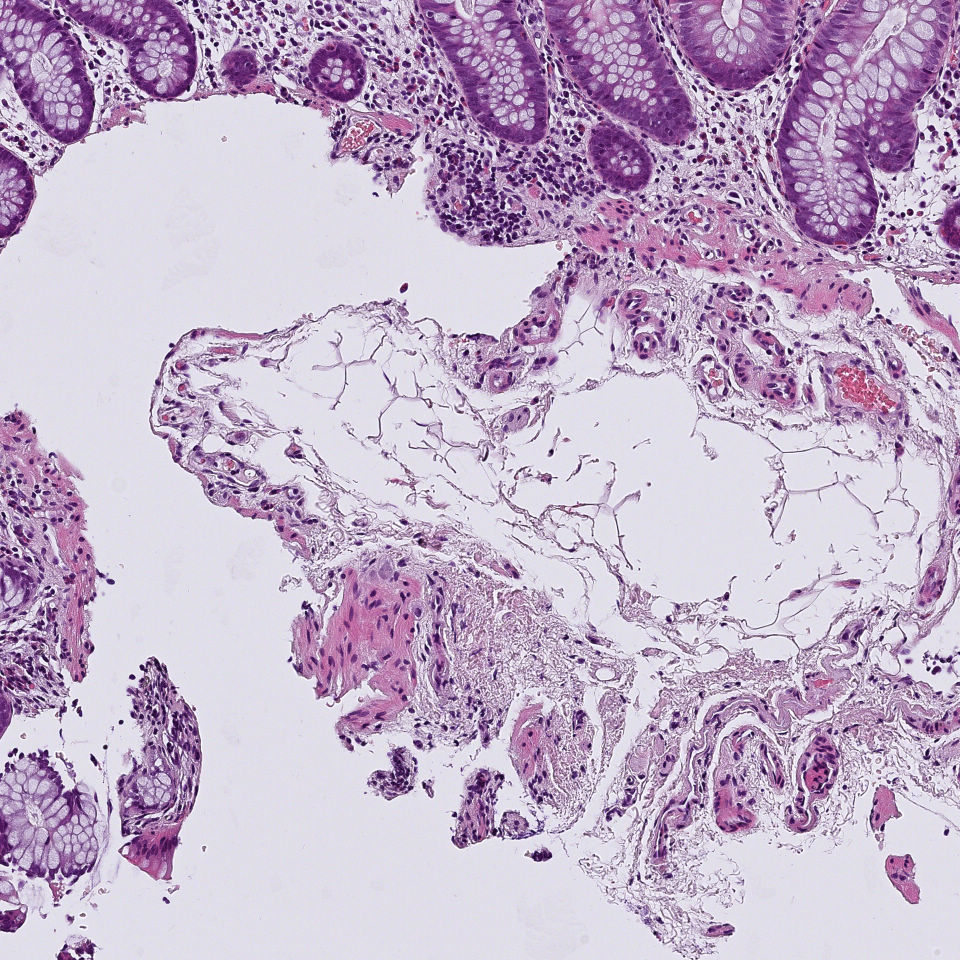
Colonic mucosa, H&E; the field is about 0.9 mm wide.
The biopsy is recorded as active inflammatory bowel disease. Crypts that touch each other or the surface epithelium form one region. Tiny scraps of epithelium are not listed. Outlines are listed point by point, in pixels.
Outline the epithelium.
(0, 0) (0, 83) (13, 85) (49, 136) (64, 144) (80, 140) (96, 99) (79, 44) (31, 0)
(57, 0) (77, 21) (126, 49) (129, 73) (147, 94) (168, 101) (192, 85) (196, 40) (169, 0)
(237, 50) (230, 52) (223, 59) (222, 74) (232, 85) (244, 90) (256, 78) (258, 63) (249, 52)
(335, 42) (314, 55) (309, 65) (309, 76) (325, 97) (346, 103) (358, 97) (363, 90) (366, 66) (356, 49) (346, 43)
(419, 0) (474, 119) (500, 138) (538, 143) (549, 123) (547, 85) (517, 0)
(543, 0) (572, 77) (595, 102) (665, 144) (695, 129) (693, 106) (667, 67) (643, 0)
(596, 130) (589, 141) (588, 150) (593, 167) (599, 175) (619, 189) (639, 191) (645, 188) (652, 175) (652, 163) (645, 149) (630, 135) (616, 127)
(669, 0) (682, 48) (705, 77) (724, 88) (752, 88) (788, 52) (793, 0) (741, 0) (734, 26) (725, 20) (726, 0)
(953, 0) (839, 0) (816, 33) (776, 144) (785, 197) (809, 238) (848, 246) (873, 228) (880, 202) (867, 162) (893, 174) (911, 160) (914, 109) (942, 66); excluding (902, 8) (906, 12) (906, 22) (902, 31) (889, 37) (883, 46) (863, 64) (859, 71) (857, 71) (856, 64) (863, 52) (864, 46) (873, 36) (884, 17) (890, 10) (894, 8)
(0, 145) (1, 239) (13, 234) (27, 218) (36, 188) (27, 163)
(957, 202) (944, 213) (938, 222) (938, 228) (944, 241) (959, 252) (959, 202)
(0, 561) (0, 620) (3, 620) (31, 602) (37, 589) (37, 582) (29, 572) (17, 569) (8, 562)
(41, 752) (0, 774) (0, 902) (12, 906) (0, 910) (0, 928) (8, 933) (27, 918) (9, 867) (49, 881) (79, 877) (92, 870) (100, 853) (91, 791) (84, 783) (67, 789)
(155, 742) (146, 744) (141, 763) (119, 793) (120, 811) (126, 816) (161, 813) (176, 802) (178, 776) (167, 754)
(180, 828) (174, 826) (158, 832) (142, 833) (120, 847) (118, 851) (153, 878) (168, 880) (174, 867) (174, 852) (178, 846)
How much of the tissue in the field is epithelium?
About 20%.